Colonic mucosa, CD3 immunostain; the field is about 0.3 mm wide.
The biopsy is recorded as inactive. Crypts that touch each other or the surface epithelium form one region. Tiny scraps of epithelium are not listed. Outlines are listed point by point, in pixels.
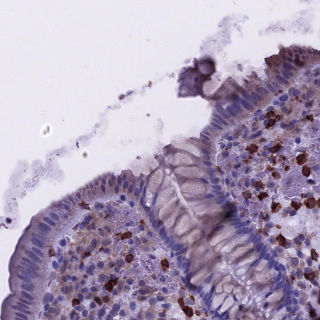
Epithelium:
319,48 283,46 261,67 220,84 215,57 186,67 178,93 208,104 207,123 132,168 100,173 33,216 7,264 0,319 38,319 57,243 85,212 113,200 143,215 210,319 309,319 286,268 226,190 217,156 230,131 319,66
Epithelium makes up about 45% of the tissue, in 1 region, 1 cut by the border.